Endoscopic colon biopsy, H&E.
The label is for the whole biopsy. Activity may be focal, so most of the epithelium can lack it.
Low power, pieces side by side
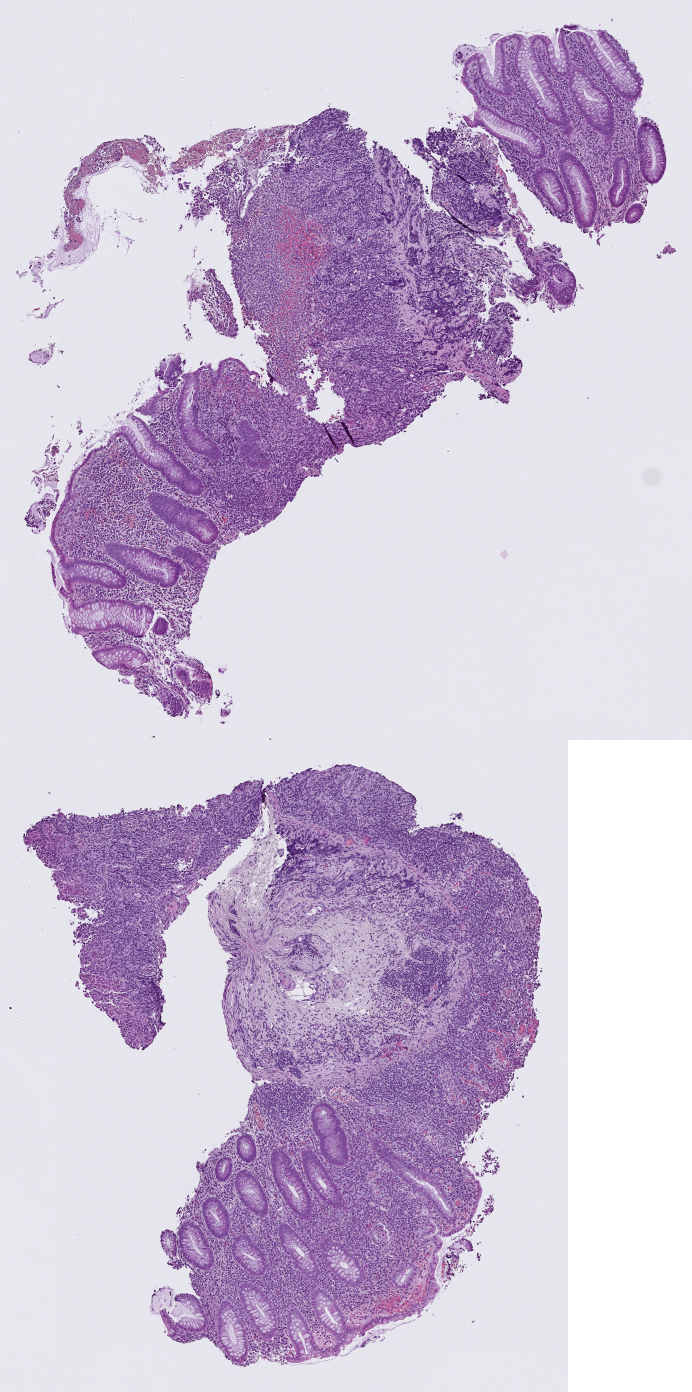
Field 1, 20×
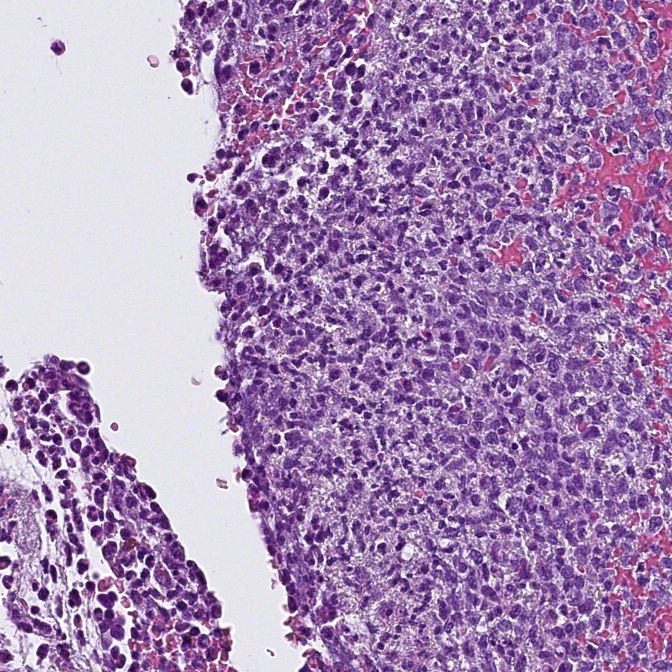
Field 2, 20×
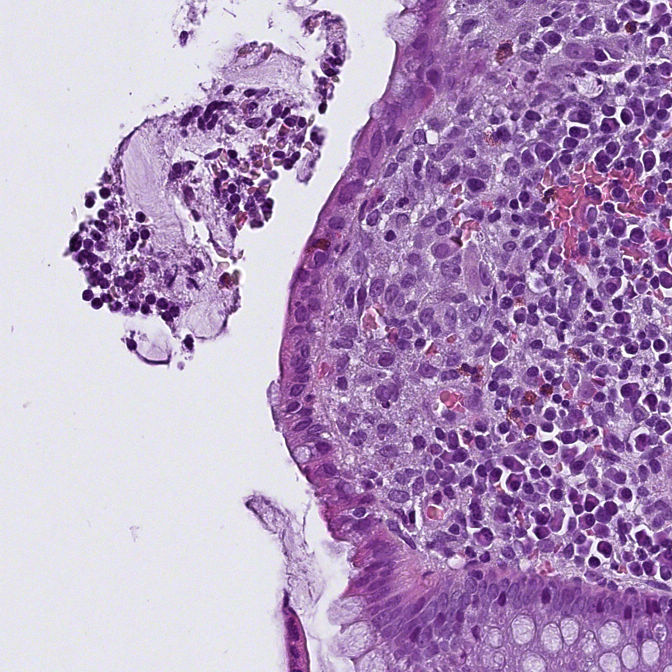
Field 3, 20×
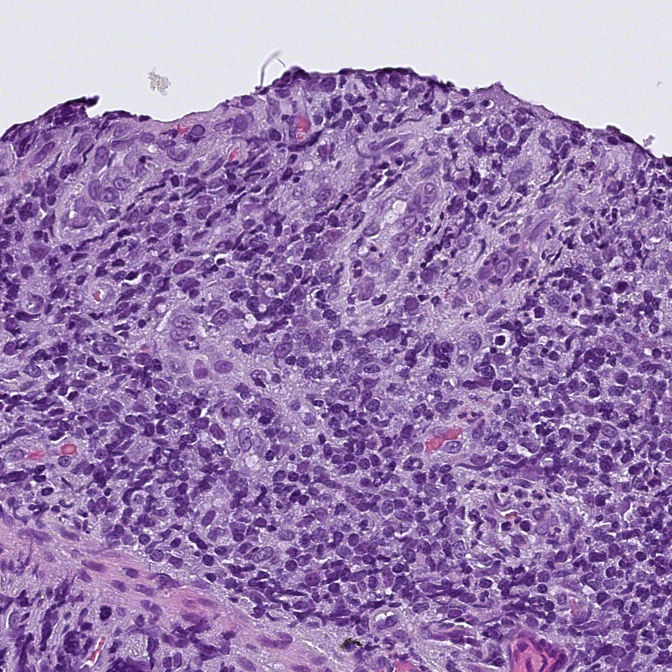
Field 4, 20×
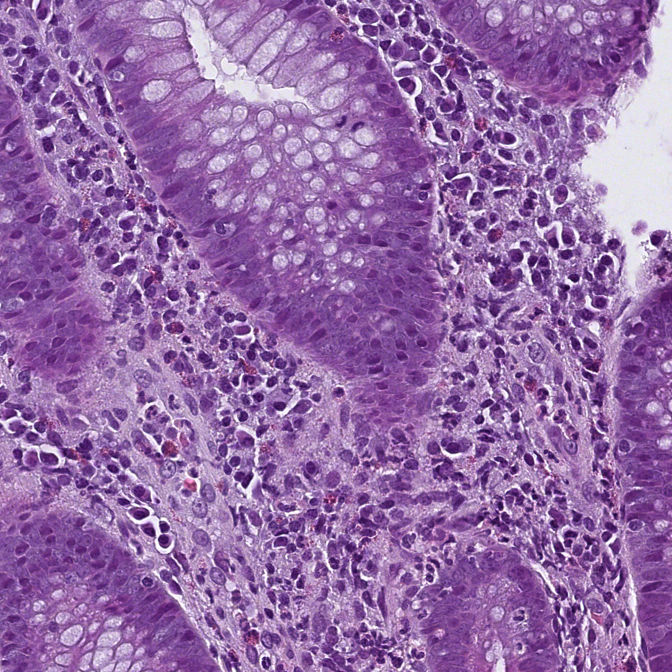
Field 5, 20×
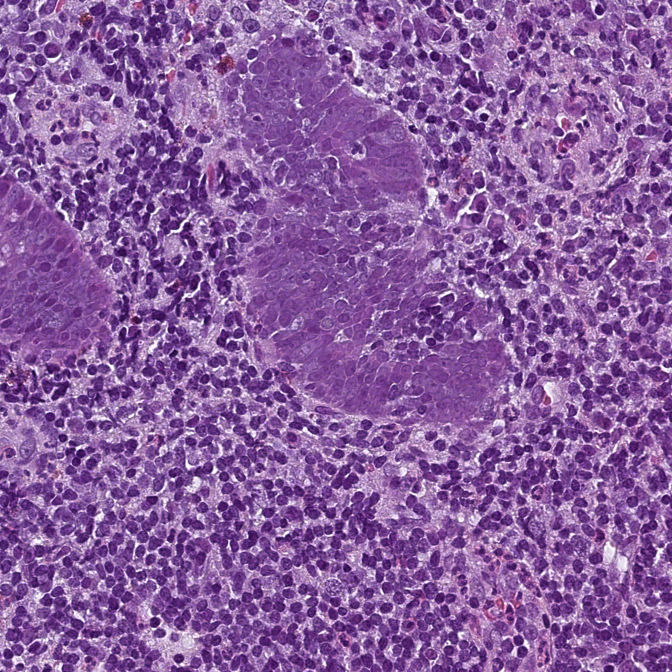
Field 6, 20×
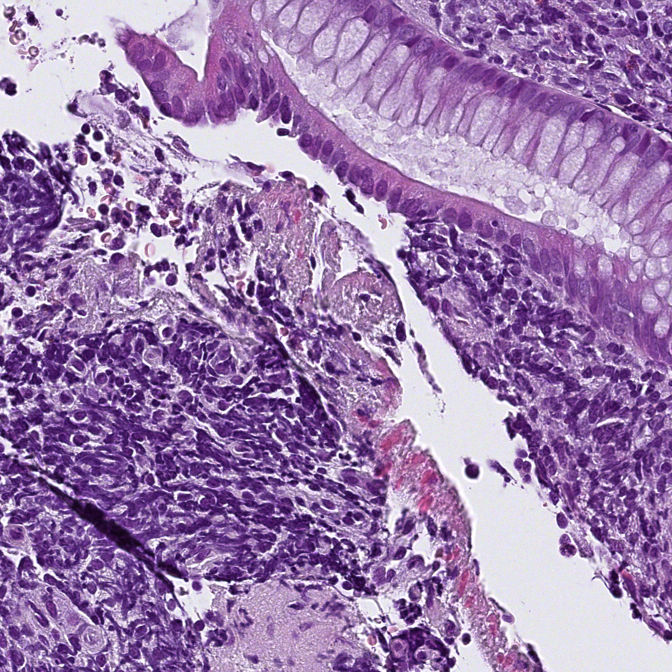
Active colitis: neutrophils are present within the epithelium.